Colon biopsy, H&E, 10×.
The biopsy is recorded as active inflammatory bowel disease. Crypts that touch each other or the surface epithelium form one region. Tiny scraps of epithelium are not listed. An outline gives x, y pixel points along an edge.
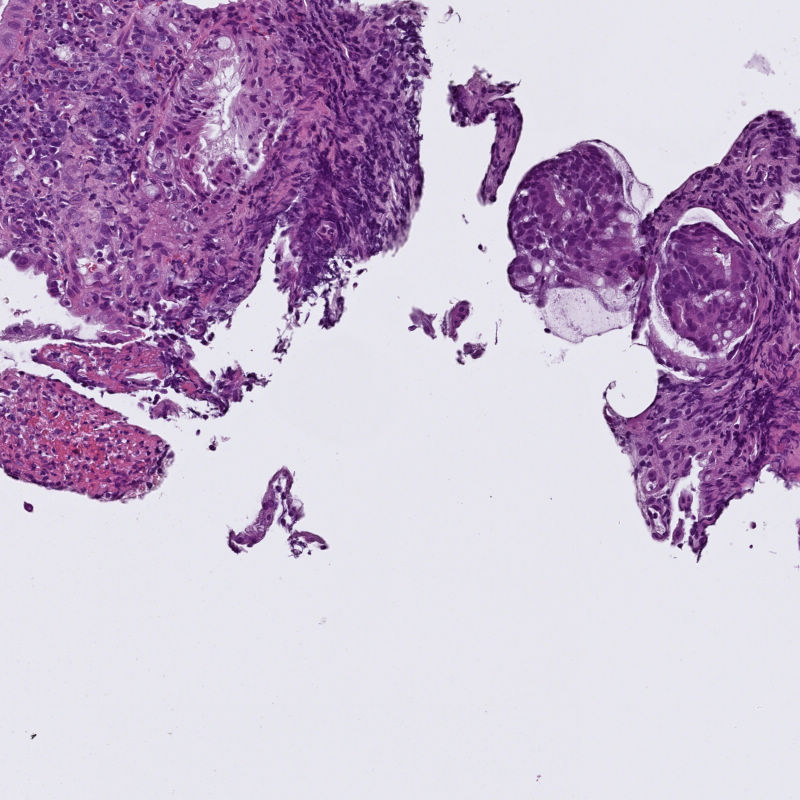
Epithelium:
(37, 0) (8, 2) (0, 22) (0, 64) (19, 46)
(241, 23) (206, 30) (140, 160) (142, 199) (185, 232) (215, 220) (250, 188) (293, 117) (271, 44)
(0, 243) (0, 259) (7, 258) (16, 270) (43, 274) (47, 294) (68, 315) (83, 322) (71, 328) (57, 323) (16, 322) (0, 332) (1, 341) (17, 344) (67, 338) (99, 346) (141, 337) (140, 323) (123, 303) (108, 292) (90, 287) (75, 266) (26, 252) (10, 243)
(530, 170) (508, 208) (511, 286) (541, 308) (562, 290) (587, 290) (600, 301) (620, 293) (635, 340) (651, 315) (657, 274) (671, 327) (700, 355) (670, 348) (651, 329) (646, 346) (657, 363) (707, 384) (729, 373) (767, 299) (749, 249) (710, 222) (683, 225) (664, 250) (654, 249) (620, 171) (597, 146) (579, 144)
(289, 470) (285, 468) (279, 470) (270, 480) (261, 510) (254, 524) (243, 532) (231, 531) (229, 533) (228, 545) (234, 553) (239, 554) (245, 546) (253, 547) (266, 536) (281, 502) (285, 504) (278, 521) (285, 529) (291, 531) (294, 524) (303, 516) (302, 510) (294, 505) (291, 489) (294, 479)
Epithelium makes up about 25% of the tissue, in 5 regions, 2 cut by the border.